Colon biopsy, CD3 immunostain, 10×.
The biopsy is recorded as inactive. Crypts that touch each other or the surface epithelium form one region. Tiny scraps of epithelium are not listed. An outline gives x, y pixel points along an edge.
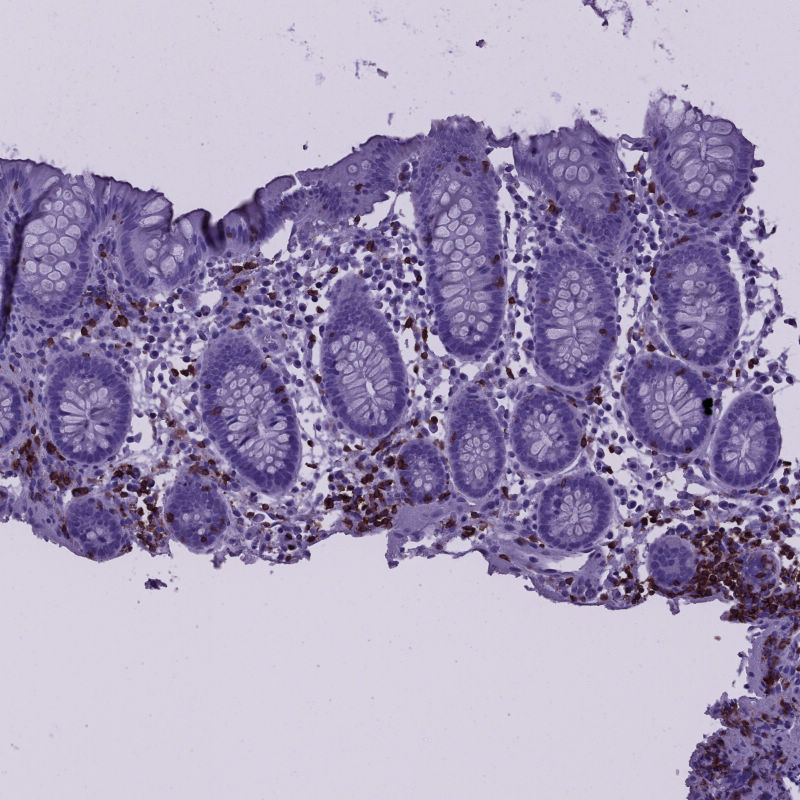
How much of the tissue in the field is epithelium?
About 45%.
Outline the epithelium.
616,147 586,122 523,142 515,132 496,138 482,121 454,116 436,121 426,134 373,136 331,165 277,177 217,220 203,208 176,216 163,193 110,176 71,175 45,162 2,158 0,345 13,300 46,319 76,305 92,269 94,239 108,227 116,230 127,278 156,294 178,286 204,260 251,251 288,225 334,225 366,215 395,187 400,166 415,159 409,192 436,328 449,352 475,360 496,339 505,306 499,179 489,154 511,146 521,178 579,233 613,249 627,211
662,93 649,103 643,123 652,174 677,209 695,219 715,219 749,181 752,144 728,119
564,246 552,249 538,268 534,360 556,383 577,386 595,379 613,356 617,305 599,265
688,244 661,259 654,290 674,350 692,363 710,366 719,363 737,339 739,288 717,251
0,375 0,450 12,442 23,423 23,404 19,390 12,381
75,352 54,365 46,391 49,429 62,453 81,463 99,463 123,442 133,395 112,364
230,333 203,356 203,420 245,479 266,493 282,494 300,466 296,414 276,371 249,339
347,275 335,284 330,297 330,316 319,352 321,389 350,430 374,438 406,415 407,367 367,286 357,276
644,357 624,385 629,423 652,448 689,453 708,435 713,416 710,393 695,373 675,360
0,487 0,521 7,518 15,517 19,513 19,506 14,497
72,502 62,523 64,535 72,547 96,561 105,561 118,555 124,546 125,537 115,516 93,498
189,469 176,477 169,491 165,520 175,538 199,552 221,540 228,511 220,495 196,470
412,441 400,450 397,479 410,502 426,505 443,493 446,475 435,448 422,440
463,393 451,403 447,416 448,453 457,487 469,497 479,499 501,478 505,443 487,403 475,395
538,391 516,403 511,440 526,469 552,474 575,459 581,433 568,404 545,391
591,472 566,477 544,492 538,527 550,546 575,553 589,547 608,527 612,498 601,479
757,393 746,393 729,406 714,442 714,473 730,486 747,487 765,479 779,451 774,407
662,537 648,549 648,574 661,586 679,587 687,583 694,573 693,554 677,538
756,550 746,558 744,568 750,578 755,581 765,581 774,574 776,563 773,556 767,551